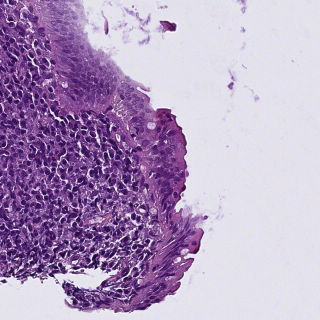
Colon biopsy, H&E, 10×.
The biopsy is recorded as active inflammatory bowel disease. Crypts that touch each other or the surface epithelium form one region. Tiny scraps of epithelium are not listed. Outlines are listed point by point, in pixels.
Epithelium makes up about 30% of the tissue, in 1 region, 1 cut by the border.
Epithelium:
36,0 52,44 59,93 78,110 117,111 150,153 150,185 164,248 130,305 133,311 145,310 178,290 204,234 200,218 179,207 188,174 186,138 168,110 154,108 137,83 90,43 81,0